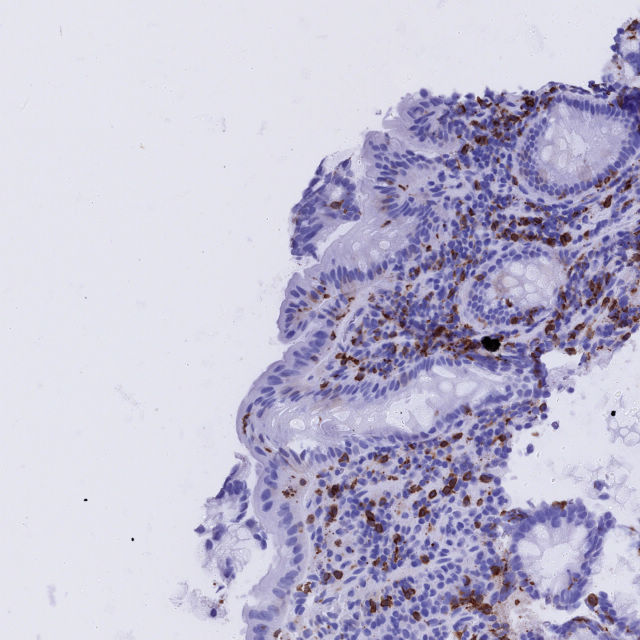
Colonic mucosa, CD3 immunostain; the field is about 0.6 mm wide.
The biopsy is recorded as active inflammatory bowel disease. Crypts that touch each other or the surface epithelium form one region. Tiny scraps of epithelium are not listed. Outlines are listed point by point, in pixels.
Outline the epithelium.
427,88 405,97 393,118 365,134 359,178 348,175 347,159 334,170 320,165 292,211 290,252 305,265 288,280 278,309 277,339 286,348 239,405 236,433 248,455 205,507 213,525 204,562 225,584 247,565 242,532 259,550 274,551 248,592 256,602 241,610 244,639 280,638 304,577 309,539 296,489 301,476 383,445 425,441 486,407 525,398 535,378 525,354 474,351 428,357 392,378 338,379 319,370 341,320 336,296 398,273 445,226 442,211 414,188 433,170 429,155 452,150 469,127
623,99 557,95 545,101 518,157 519,173 535,192 575,198 610,183 639,148 639,112
633,18 617,28 612,48 623,62 639,74 639,18
577,253 566,246 525,246 504,252 468,286 463,315 484,328 531,325 567,296
512,522 507,555 512,584 523,601 574,612 590,597 599,616 595,620 578,615 561,624 550,623 550,635 544,639 639,639 637,599 619,593 610,596 604,590 592,592 611,532 619,529 628,534 639,557 639,517 636,526 628,526 609,511 597,516 580,500 559,500; excluding 572,549 573,553 562,568 554,574 542,572 543,568 541,566 541,560 546,550 559,545 567,545
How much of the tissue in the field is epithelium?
About 45%.